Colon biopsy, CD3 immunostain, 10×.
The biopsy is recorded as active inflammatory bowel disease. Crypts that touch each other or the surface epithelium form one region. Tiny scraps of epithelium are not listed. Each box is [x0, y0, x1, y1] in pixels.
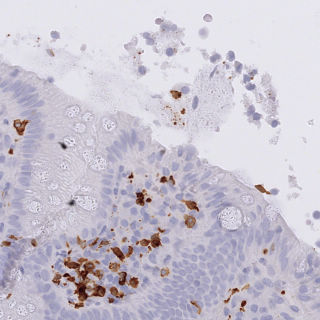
Epithelium:
[0, 53, 319, 319]
Epithelium makes up about 60% of the tissue, in 1 region, 1 cut by the border.